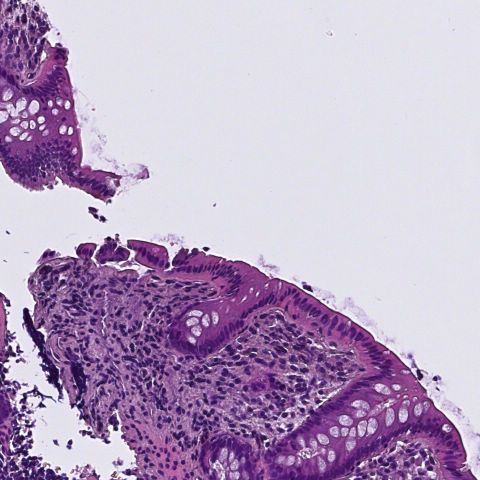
Colon biopsy, H&E, 10×.
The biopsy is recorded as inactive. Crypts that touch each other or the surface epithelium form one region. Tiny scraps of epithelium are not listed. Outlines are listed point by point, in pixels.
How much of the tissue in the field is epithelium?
About 40%.
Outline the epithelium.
0,63 0,160 11,178 34,190 60,180 97,199 111,199 119,185 116,176 83,162 66,49 57,43 50,46 31,84
81,248 102,265 132,260 164,277 213,287 211,297 183,306 169,323 169,345 181,354 207,357 255,314 280,310 314,336 357,356 359,376 263,455 230,434 204,443 198,467 206,479 339,479 405,440 427,445 444,479 477,479 458,429 408,367 367,330 294,284 243,261 181,248 171,257 166,247 150,241